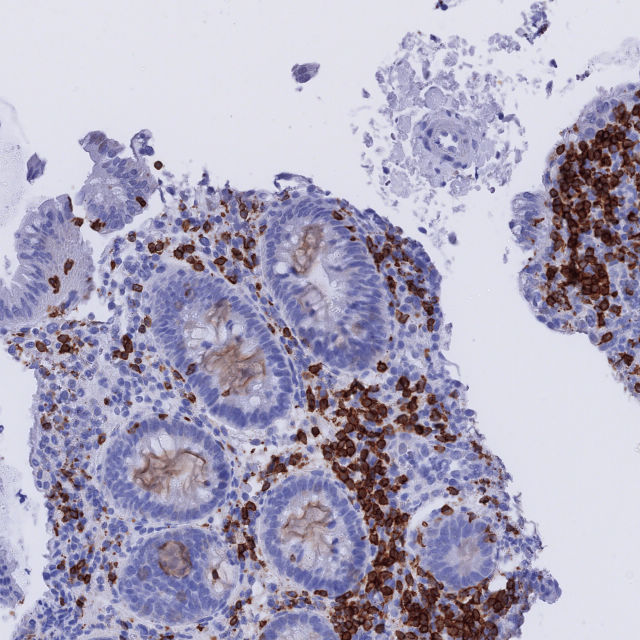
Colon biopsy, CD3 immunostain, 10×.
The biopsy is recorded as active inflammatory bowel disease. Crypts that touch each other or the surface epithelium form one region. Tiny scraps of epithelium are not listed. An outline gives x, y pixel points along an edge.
Epithelium:
317,64 304,63 294,65 291,70 294,79 301,84 309,81 318,71 319,66
147,131 132,137 129,156 125,146 102,131 86,136 92,168 75,197 62,195 29,212 15,235 18,269 10,283 0,278 0,325 32,321 66,292 65,260 82,227 77,207 100,233 125,228 145,210 161,181 144,160 154,154
294,196 267,222 267,281 307,348 333,367 362,370 388,340 381,279 341,213 315,194
541,190 525,190 512,201 511,233 516,242 526,249 537,246 544,234 546,195
170,274 152,297 152,330 209,412 241,430 284,418 293,377 252,306 205,269
127,427 104,461 103,482 118,507 134,516 171,522 198,520 217,508 227,493 230,468 211,436 187,422 162,417
296,475 265,507 264,550 280,575 321,595 342,595 361,578 367,558 362,521 330,480
0,540 0,605 13,607 24,597 21,589 21,563 15,553
233,549 198,529 153,537 122,569 122,598 139,616 169,625 213,614 241,578
259,639 339,639 339,635 324,619 295,612 280,616
437,520 417,539 431,575 456,591 474,589 490,582 498,562 497,537 485,523 463,515
Epithelium makes up about 30% of the tissue, in 11 regions, 3 cut by the border.